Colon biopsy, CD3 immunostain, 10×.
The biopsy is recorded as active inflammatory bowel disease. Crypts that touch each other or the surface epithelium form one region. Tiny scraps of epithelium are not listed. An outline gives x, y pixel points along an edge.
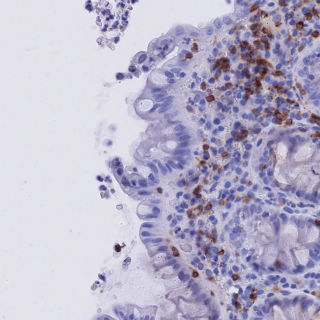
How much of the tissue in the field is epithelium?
About 45%.
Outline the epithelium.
257,0 233,0 229,12 203,26 173,26 131,56 129,64 148,76 132,102 145,130 131,162 117,156 110,167 137,203 139,239 145,249 142,264 164,290 154,304 118,304 95,319 222,319 216,300 167,233 164,185 188,165 196,144 184,113 183,89 200,45 241,20
319,46 304,57 297,68 297,85 302,95 319,109
225,227 230,245 259,273 299,274 319,261 317,219 249,204 241,206
276,133 258,152 256,173 273,188 304,201 319,203 319,135 293,131
319,302 306,296 269,299 256,308 251,319 319,319